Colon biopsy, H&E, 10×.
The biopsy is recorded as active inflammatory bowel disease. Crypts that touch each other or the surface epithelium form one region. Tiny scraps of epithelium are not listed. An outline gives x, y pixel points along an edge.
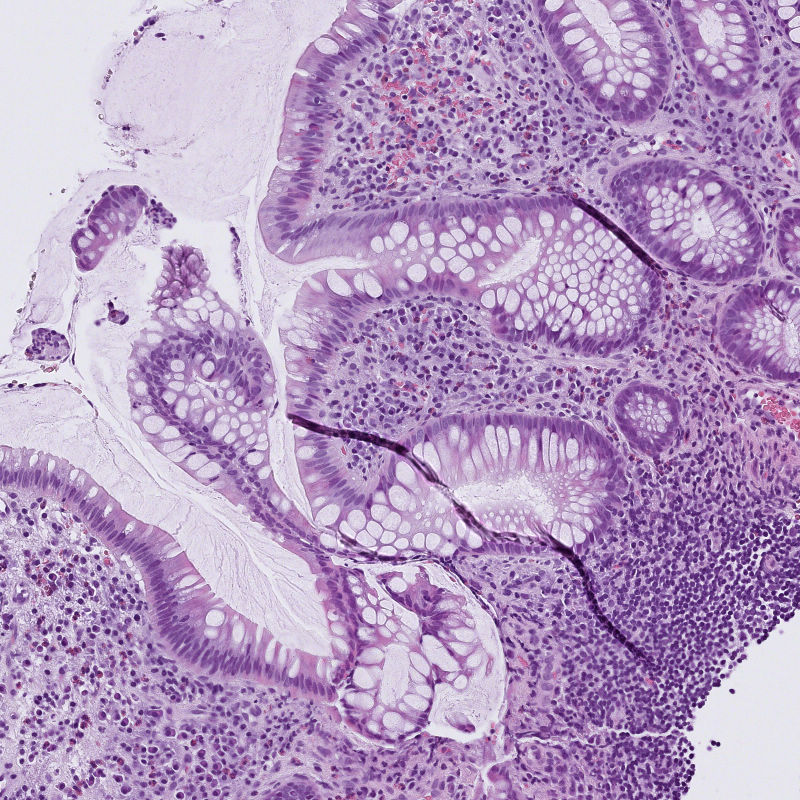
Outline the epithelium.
348,0 323,37 335,49 313,42 297,63 276,150 283,167 274,170 257,216 269,252 288,264 340,257 366,264 336,271 346,294 332,288 326,270 298,292 289,325 278,327 285,416 312,518 271,466 272,358 249,320 208,284 195,247 164,249 151,295 159,327 141,331 126,376 134,421 148,442 243,507 307,565 329,653 285,647 224,604 165,529 134,517 65,460 1,445 0,492 61,504 118,559 127,557 143,581 156,637 187,668 338,702 353,730 393,745 423,731 438,686 462,689 493,664 478,637 457,636 476,631 464,598 434,584 423,565 450,571 464,557 581,554 613,524 627,482 618,451 586,423 506,412 422,425 388,441 389,464 376,479 359,481 320,418 330,375 361,320 416,294 476,304 506,343 602,359 638,343 663,301 660,277 630,234 671,266 717,285 751,276 766,247 737,188 671,158 638,160 612,177 623,229 573,192 312,215 341,84 389,40 392,9 407,0; excluding 360,565 389,564 401,566 413,564 419,568 413,583 407,582 402,572 394,570 379,573 375,578 381,588 392,599 417,615 420,633 416,638 416,643 412,649 413,652 423,656 426,652 424,638 432,637 457,663 456,670 446,670 435,662 429,662 428,671 420,675 421,681 418,682 411,679 404,694 391,703 386,703 381,698 382,682 380,679 377,678 369,687 361,686 356,681 356,673 360,669 369,672 382,670 386,663 384,654 390,645 396,644 405,635 403,623 395,615 393,610 380,605 380,602 386,598 378,598 377,591 366,582 365,574 359,567; excluding 557,477 557,487 554,492 557,512 548,523 545,523 532,510 526,510 523,507 510,505 493,506 488,509 480,507 473,511 453,499 451,507 432,517 427,528 411,527 408,532 402,533 397,525 391,530 394,535 391,541 383,542 378,537 372,548 350,537 341,528 341,524 348,522 353,513 360,513 367,524 373,522 381,526 383,521 374,515 375,508 385,508 389,513 396,515 401,524 414,523 418,512 399,508 393,502 392,490 401,489 411,499 417,500 419,496 415,491 416,488 424,491 428,486 443,489 448,481 465,483 468,462 472,466 471,478 476,482 481,480 483,474 492,474 499,479 517,474; excluding 540,240 537,261 529,270 521,273 509,281 505,282 500,281 482,286 479,285 480,282 488,280 492,274 496,273 500,268 507,264 516,254 522,250 526,242 531,238 536,238; excluding 704,209 710,218 715,231 714,235 706,239 698,237 691,245 684,247 683,243 693,235 693,215
531,0 555,56 598,109 627,126 655,113 669,86 672,62 665,36 643,0 597,0 620,32 618,52 575,0
671,0 683,52 698,78 718,97 746,97 756,83 761,53 741,1; excluding 706,10 711,10 721,20 724,31 724,44 721,47 708,45 700,32 701,17
763,0 774,23 781,29 787,41 799,51 799,0
798,79 793,82 781,95 779,101 780,123 788,136 793,148 799,156
141,188 128,185 112,190 91,214 80,218 71,247 81,272 95,269 109,249 135,228 149,202
792,207 784,212 778,225 776,248 781,265 799,278 799,207
32,331 32,339 42,344 41,351 36,356 39,361 51,363 71,356 72,344 62,333 44,327
631,384 614,402 615,420 635,448 649,456 661,454 669,447 682,417 681,406 676,398 659,386
746,287 722,314 722,346 746,370 776,381 799,381 799,288 780,279
444,716 447,724 463,733 469,734 476,730 475,726 460,711 453,712 450,717 446,715
472,799 524,798 514,781 509,765 505,762 496,762 485,768 477,778
324,799 313,782 294,779 263,799
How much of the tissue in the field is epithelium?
About 40%.